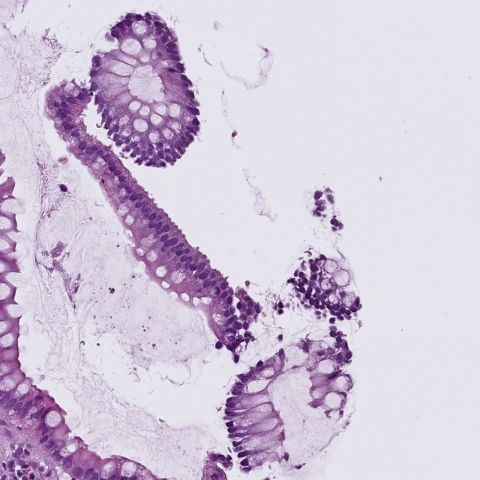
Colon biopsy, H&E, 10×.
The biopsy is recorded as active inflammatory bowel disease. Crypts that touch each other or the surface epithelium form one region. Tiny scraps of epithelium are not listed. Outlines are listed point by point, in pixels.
Epithelium makes up about 50% of the tissue, in 6 regions, 2 cut by the border.
Epithelium:
129,14 107,35 115,46 92,59 87,80 65,80 47,94 46,115 103,189 151,280 201,311 219,344 233,350 250,338 255,303 229,285 114,152 87,131 92,103 116,145 164,166 179,159 200,130 199,103 175,35 153,15
7,177 0,183 0,416 21,429 48,465 73,479 165,479 127,457 102,457 72,434 65,411 23,370 20,319 11,312 17,305 17,288 10,276 20,269 13,237 18,223 5,208 14,199 16,185
313,260 309,274 301,281 305,297 336,316 356,313 362,303 355,292 348,289 354,279 351,271 334,258 322,255
282,351 242,373 225,406 228,436 244,472 263,466 270,458 278,464 286,459 277,451 285,439 284,423 271,394 271,386 286,370 287,359
334,331 330,334 333,340 331,345 319,345 316,348 309,342 303,345 308,354 306,369 311,381 311,404 328,412 341,410 345,406 353,384 345,370 351,359 351,352 342,335
210,454 204,464 201,479 228,479 226,473 231,465 230,459 219,453